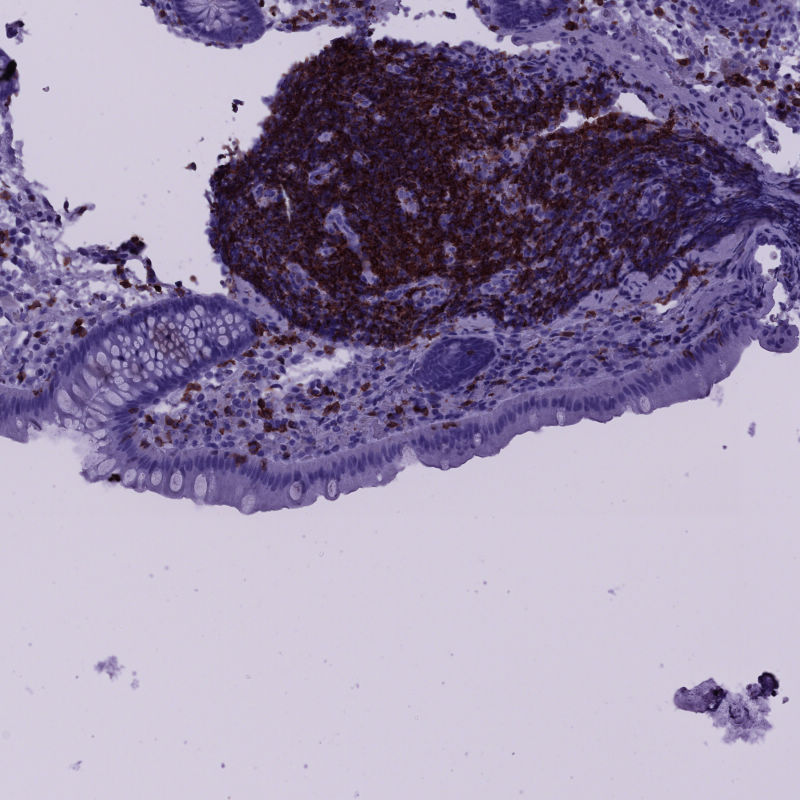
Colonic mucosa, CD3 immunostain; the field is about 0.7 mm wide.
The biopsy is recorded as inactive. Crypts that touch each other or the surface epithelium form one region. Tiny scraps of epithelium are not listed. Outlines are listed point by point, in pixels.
Epithelium makes up about 20% of the tissue, in 6 regions, 5 cut by the border.
Epithelium:
0,48 0,103 17,91 17,72 13,61
172,0 182,24 205,39 244,44 265,31 259,0
494,15 501,29 520,33 559,16 571,0 493,0
699,0 711,13 732,19 753,15 775,0
0,436 24,443 46,425 63,432 73,429 94,450 83,466 95,481 126,481 137,492 254,514 386,486 404,470 405,459 456,466 545,427 604,421 627,412 649,414 696,399 727,377 753,343 789,353 799,332 788,319 772,326 744,314 620,379 521,395 489,414 394,436 381,447 279,465 229,450 144,446 139,418 148,407 236,358 258,338 258,325 246,309 219,295 196,294 137,306 103,323 75,344 36,389 0,385
490,344 481,338 454,337 439,341 422,358 415,378 431,389 454,389 475,377 487,366 490,360